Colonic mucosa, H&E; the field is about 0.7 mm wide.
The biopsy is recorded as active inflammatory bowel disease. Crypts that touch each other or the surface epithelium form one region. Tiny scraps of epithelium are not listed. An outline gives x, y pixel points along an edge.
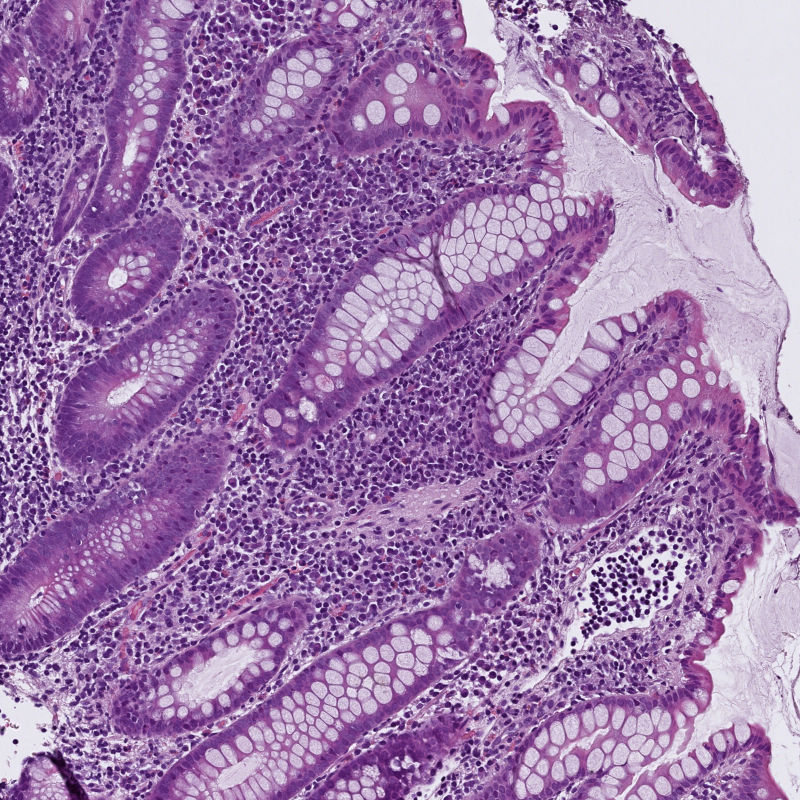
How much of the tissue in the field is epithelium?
About 45%.
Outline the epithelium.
(105, 0) (42, 0) (28, 25) (17, 28) (1, 46) (2, 135) (29, 127) (45, 106) (51, 71) (67, 68) (87, 54) (89, 30) (97, 24)
(208, 0) (133, 3) (105, 113) (108, 157) (98, 177) (95, 156) (85, 154) (62, 192) (54, 235) (62, 237) (70, 230) (97, 235) (136, 210) (188, 73) (188, 31)
(315, 0) (310, 34) (275, 52) (241, 88) (209, 160) (215, 173) (238, 177) (300, 141) (351, 66) (362, 34) (379, 18) (406, 12) (422, 17) (469, 84) (459, 86) (416, 48) (392, 51) (363, 74) (333, 117) (329, 135) (336, 149) (363, 155) (413, 138) (494, 146) (517, 134) (525, 145) (515, 182) (464, 192) (383, 242) (345, 276) (280, 385) (259, 408) (257, 422) (268, 442) (287, 451) (304, 444) (369, 389) (404, 371) (439, 338) (574, 243) (577, 252) (548, 282) (537, 317) (496, 359) (479, 390) (475, 425) (482, 447) (510, 461) (548, 445) (595, 398) (626, 348) (658, 328) (659, 349) (609, 391) (558, 464) (546, 504) (553, 522) (581, 527) (609, 515) (653, 478) (686, 432) (705, 429) (730, 452) (725, 470) (740, 503) (768, 522) (795, 523) (799, 506) (769, 463) (760, 426) (743, 398) (722, 383) (708, 318) (685, 291) (667, 291) (599, 321) (609, 342) (589, 333) (574, 362) (535, 391) (568, 324) (572, 297) (609, 247) (616, 202) (607, 190) (566, 192) (564, 138) (546, 102) (518, 99) (502, 103) (502, 113) (492, 110) (499, 75) (488, 54) (466, 45) (460, 1)
(544, 54) (543, 65) (550, 81) (566, 91) (575, 104) (590, 115) (599, 116) (628, 144) (658, 163) (688, 200) (703, 207) (724, 208) (741, 194) (742, 176) (730, 158) (724, 127) (683, 49) (672, 56) (678, 86) (697, 117) (710, 159) (708, 170) (676, 141) (636, 114) (627, 103) (625, 87) (611, 81) (595, 61) (586, 56)
(0, 160) (0, 220) (8, 209) (13, 190) (12, 173) (8, 166)
(177, 218) (161, 214) (103, 242) (74, 280) (71, 304) (76, 318) (99, 328) (120, 323) (144, 308) (180, 260) (184, 230)
(229, 291) (193, 291) (79, 371) (55, 424) (64, 466) (81, 475) (124, 454) (203, 382) (236, 324)
(222, 430) (162, 454) (94, 509) (29, 542) (0, 575) (1, 656) (49, 646) (173, 553) (223, 477) (230, 448)
(309, 605) (292, 598) (260, 607) (132, 680) (112, 704) (116, 728) (133, 738) (172, 738) (235, 712) (278, 672); excluding (253, 653) (253, 659) (214, 696) (199, 701) (190, 701) (182, 696) (182, 691) (194, 674) (203, 672) (213, 660) (242, 648)
(536, 531) (519, 525) (473, 548) (443, 604) (393, 619) (316, 660) (179, 761) (148, 799) (292, 798) (464, 660) (479, 617) (500, 610) (537, 569)
(761, 532) (749, 523) (736, 530) (711, 605) (684, 650) (680, 672) (665, 688) (649, 695) (599, 697) (555, 714) (467, 799) (549, 799) (578, 780) (584, 782) (570, 799) (680, 799) (721, 763) (745, 758) (743, 771) (722, 799) (789, 799) (773, 777) (772, 744) (759, 725) (746, 722) (743, 734) (736, 726) (720, 729) (686, 750) (714, 692) (703, 662) (726, 631) (723, 620) (733, 613) (732, 600) (747, 572) (763, 554)
(11, 798) (110, 799) (104, 796) (89, 795) (78, 782) (62, 756) (58, 753) (49, 752) (35, 754) (26, 761)
(467, 723) (453, 714) (434, 717) (348, 763) (306, 799) (405, 799) (432, 780) (434, 762) (458, 742)